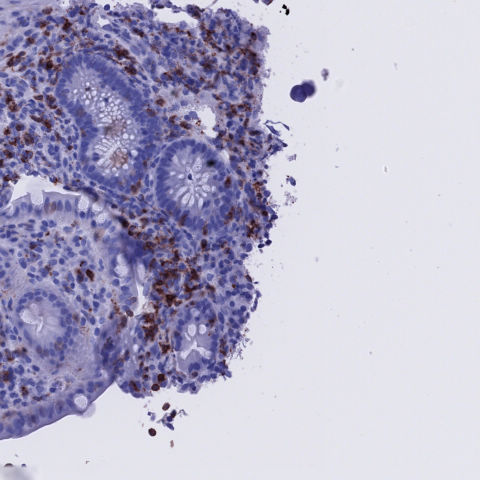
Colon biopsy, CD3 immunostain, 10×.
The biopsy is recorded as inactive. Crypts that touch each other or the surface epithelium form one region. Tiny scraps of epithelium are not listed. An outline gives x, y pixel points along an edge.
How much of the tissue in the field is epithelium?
About 30%.
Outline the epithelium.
(73, 56) (57, 76) (55, 93) (81, 130) (83, 173) (109, 189) (132, 193) (161, 140) (159, 115) (117, 68) (87, 52)
(9, 184) (0, 195) (0, 226) (21, 219) (57, 219) (89, 229) (106, 262) (120, 311) (133, 318) (139, 307) (139, 297) (147, 296) (150, 291) (152, 258) (146, 247) (128, 233) (116, 214) (106, 204) (86, 194) (44, 191) (39, 204) (33, 202) (29, 193) (14, 199) (14, 188)
(185, 136) (170, 145) (160, 159) (155, 178) (158, 204) (191, 231) (215, 234) (224, 230) (235, 217) (239, 201) (237, 181) (229, 165) (216, 151) (194, 137)
(47, 286) (18, 292) (13, 322) (40, 363) (71, 384) (43, 404) (0, 415) (0, 441) (28, 436) (68, 416) (84, 417) (115, 378) (111, 361) (75, 309)
(205, 299) (192, 299) (176, 314) (171, 343) (178, 365) (190, 374) (211, 367) (217, 361) (222, 348) (222, 319) (214, 306)